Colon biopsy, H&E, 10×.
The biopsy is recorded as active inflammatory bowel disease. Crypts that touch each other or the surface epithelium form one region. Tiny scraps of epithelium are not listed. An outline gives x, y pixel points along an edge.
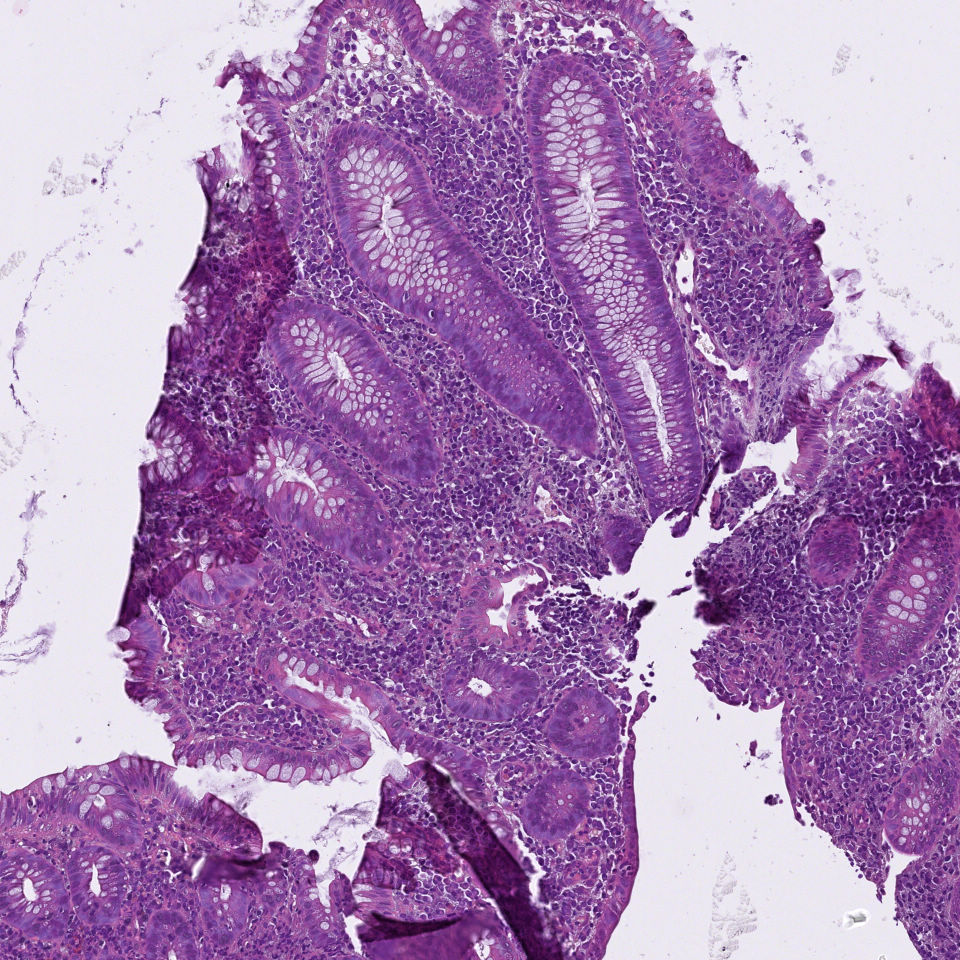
Epithelium:
512,0 468,0 440,31 425,25 415,0 323,0 312,10 278,79 252,60 232,61 214,85 224,88 239,76 246,116 241,164 247,180 243,185 234,180 234,169 219,149 201,156 199,182 209,209 264,244 289,241 302,215 301,174 284,109 322,86 331,27 342,12 363,8 388,17 400,42 460,107 483,116 492,113 505,94 494,21
333,129 325,148 331,206 365,286 424,321 513,414 556,444 591,454 598,425 575,372 435,202 415,155 375,126
553,57 531,72 523,92 546,248 618,412 652,516 685,514 672,527 677,537 688,528 703,479 685,342 638,205 615,98 581,60; excluding 639,361 646,361 649,367 649,372 652,375 656,388 658,390 657,405 663,419 662,423 659,422 658,417 652,406 652,402 644,388 644,382 642,379 641,374 638,370 638,362
544,0 575,11 611,14 626,24 642,40 654,65 662,95 662,114 679,128 688,160 716,185 740,192 765,215 792,248 802,284 803,306 798,312 812,328 812,333 791,364 782,417 771,440 777,444 793,429 796,431 798,455 788,476 796,492 811,491 828,459 827,435 838,404 851,387 884,361 872,354 846,356 843,359 846,367 841,375 833,375 835,384 830,389 822,375 810,377 806,374 805,364 822,344 834,321 833,313 827,309 834,296 829,279 821,269 823,260 816,243 824,231 823,223 819,220 808,222 780,187 771,187 757,179 757,166 726,135 712,104 716,92 711,80 688,65 695,55 692,43 684,32 672,32 671,23 650,1
199,264 192,267 182,286 185,320 172,327 167,337 168,354 178,361 200,351 235,305 229,289
272,307 270,354 307,409 387,474 417,484 429,481 440,465 431,419 375,339 310,298 285,298
925,367 919,384 929,404 927,422 945,438 959,442 959,397 936,371
151,417 146,437 156,456 139,469 145,496 189,490 216,475 232,482 256,509 375,570 392,558 393,534 369,488 306,434 262,424 250,428 231,453 220,455 211,451 195,424 171,407 160,405 160,415
727,421 721,434 721,466 726,472 732,473 741,468 749,445 742,427 734,421
954,511 932,511 916,522 867,604 856,661 872,679 886,678 918,658 952,602 959,570 959,515
125,591 117,622 117,645 128,666 125,689 145,711 164,718 162,724 173,745 175,762 199,769 207,765 217,768 229,759 238,761 245,770 269,782 294,786 304,781 329,783 361,769 372,755 369,731 352,717 350,708 333,698 358,700 392,746 414,757 414,761 405,766 403,775 389,774 384,778 379,793 384,800 405,792 424,774 437,774 436,766 439,765 480,810 512,857 520,858 511,827 490,792 488,771 481,760 460,748 416,732 380,688 342,673 301,647 269,644 259,653 257,664 264,679 285,702 307,715 334,745 332,749 294,751 251,738 200,738 158,676 165,642 156,619 129,589
170,520 157,533 155,548 171,584 208,612 236,603 258,570 251,538 210,517
538,566 525,562 507,569 487,564 472,579 456,624 456,643 464,654 449,664 442,678 443,700 455,714 499,722 528,712 537,701 537,676 486,650 515,653 542,643 530,633 525,603 542,596 548,585; excluding 537,574 541,580 537,583 526,583 523,589 512,597 511,603 506,605 511,616 507,622 508,632 505,633 500,626 491,625 486,611 488,609 497,609 503,604 504,592 502,584 518,577
610,513 602,526 602,542 619,571 627,572 644,539 645,530 631,516
843,515 820,528 810,545 810,569 828,585 842,582 853,570 858,556 857,533
0,790 0,833 35,833 77,825 102,842 84,845 70,854 66,864 69,889 59,871 33,852 18,848 0,862 0,913 22,933 47,941 64,934 74,907 94,925 108,924 119,916 127,893 127,877 119,857 108,847 124,851 143,838 138,796 164,804 225,849 207,861 197,878 204,928 210,941 219,947 230,945 241,935 253,907 261,906 272,913 285,900 283,859 295,877 296,908 314,944 324,950 350,941 345,921 350,916 362,922 372,916 395,917 393,882 388,870 391,858 424,857 432,868 446,873 458,866 431,828 404,819 382,818 374,825 375,840 366,846 356,873 350,879 333,871 335,878 328,886 330,904 325,906 320,900 314,868 320,857 317,851 306,853 301,848 271,841 270,850 264,852 263,835 257,824 211,793 198,799 174,780 176,769 162,761 122,754 104,764 43,776 12,792
582,686 573,689 558,705 547,735 563,753 590,760 614,750 620,738 620,716 600,691
646,691 642,691 638,695 637,703 629,720 627,730 629,741 623,759 623,785 620,801 623,821 627,829 624,856 616,874 615,886 606,902 603,914 598,921 595,934 588,945 587,954 584,959 604,958 612,934 631,901 635,880 640,867 639,831 634,785 634,761 636,757 637,738 633,726 643,717 649,708 649,694
707,678 704,681 704,685 709,692 712,692 720,701 732,706 738,706 739,705 744,706 747,704 748,708 751,711 757,712 759,709 766,710 770,708 773,708 780,703 783,704 781,710 782,715 780,718 780,723 781,724 780,731 782,735 781,739 781,759 784,768 783,771 784,781 790,798 794,818 801,825 804,826 805,822 801,818 801,815 797,811 796,808 797,807 797,793 796,792 796,782 794,772 787,762 786,758 787,737 790,732 788,725 788,716 793,706 793,696 789,691 783,691 780,693 773,693 770,689 766,689 762,687 761,688 750,688 744,696 739,696 733,693 724,691 722,689 722,687 718,683 710,678
957,729 947,732 935,753 904,776 884,815 885,835 902,854 919,856 931,851 945,820 959,805
570,770 556,770 547,775 524,804 523,826 545,843 565,838 580,824 588,809 589,787
152,919 145,945 146,959 200,959 194,932 181,914 164,911
456,929 454,942 461,959 522,959 502,927 493,920 469,915
Epithelium makes up about 45% of the tissue, in 23 regions, 9 cut by the border.